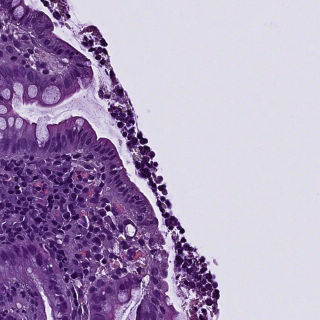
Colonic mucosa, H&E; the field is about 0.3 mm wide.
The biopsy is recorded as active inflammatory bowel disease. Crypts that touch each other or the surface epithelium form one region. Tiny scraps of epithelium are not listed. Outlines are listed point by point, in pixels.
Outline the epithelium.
0,0 0,35 3,18 30,33 57,67 55,72 43,74 24,64 0,63 0,153 48,157 81,153 99,166 110,196 143,238 145,263 123,278 101,280 89,297 90,319 120,319 136,297 139,305 135,319 181,319 170,301 168,253 159,221 115,145 80,116 42,124 17,110 18,106 50,109 87,88 93,78 89,60 54,31 44,12 26,0
0,249 0,319 72,319 61,276 39,246 20,243
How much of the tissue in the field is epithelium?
About 40%.